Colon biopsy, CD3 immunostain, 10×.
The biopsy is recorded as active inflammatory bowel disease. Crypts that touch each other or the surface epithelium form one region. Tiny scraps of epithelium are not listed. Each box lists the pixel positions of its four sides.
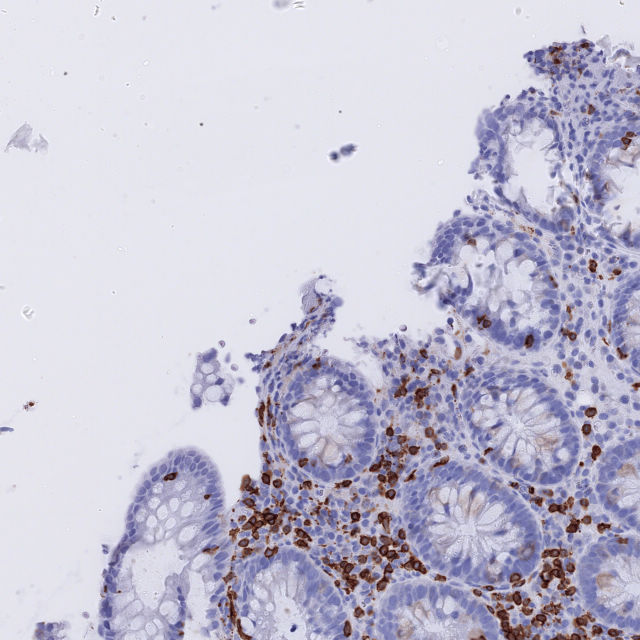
Epithelium makes up about 50% of the tissue, in 14 regions, 8 cut by the border.
Epithelium:
left=474, top=102, right=577, bottom=235
left=587, top=119, right=639, bottom=252
left=416, top=215, right=561, bottom=352
left=190, top=350, right=230, bottom=407
left=280, top=359, right=377, bottom=482
left=463, top=367, right=581, bottom=485
left=610, top=274, right=639, bottom=373
left=97, top=448, right=236, bottom=639
left=401, top=459, right=540, bottom=585
left=596, top=438, right=639, bottom=532
left=35, top=621, right=68, bottom=639
left=236, top=549, right=352, bottom=639
left=378, top=582, right=499, bottom=639
left=578, top=537, right=639, bottom=632